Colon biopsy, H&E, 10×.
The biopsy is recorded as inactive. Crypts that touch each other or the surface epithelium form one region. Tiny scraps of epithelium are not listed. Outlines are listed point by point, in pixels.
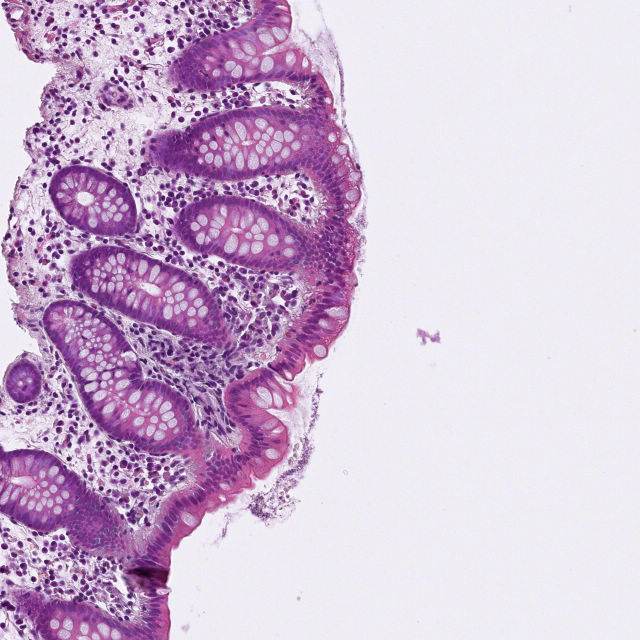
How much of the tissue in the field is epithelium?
About 50%.
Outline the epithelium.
286,0 253,0 248,22 190,47 171,73 178,84 196,92 282,82 300,91 302,105 215,114 158,135 149,153 164,168 211,181 305,173 321,198 310,227 260,202 217,195 189,205 174,228 181,242 197,253 258,271 296,275 308,297 275,359 228,389 225,404 239,429 233,447 201,432 180,393 144,376 123,332 103,313 74,299 55,301 46,309 44,328 92,419 111,437 148,453 189,456 192,480 161,506 149,531 132,536 107,500 59,458 38,449 6,450 0,444 0,512 42,532 64,529 82,547 118,558 139,598 134,619 122,622 87,603 21,591 15,601 43,639 170,638 171,552 206,513 254,488 256,480 265,479 291,448 290,431 270,410 285,412 295,406 295,377 307,363 328,355 349,322 361,247 352,221 362,196 361,169 337,123 335,100 320,68 293,41
53,177 49,195 55,209 68,224 94,235 121,236 135,229 139,219 132,193 122,182 85,165 71,165
72,260 75,285 98,303 219,348 228,339 217,300 195,276 128,247 99,246
27,360 15,363 5,376 6,391 11,399 17,403 34,401 39,396 43,384 39,369